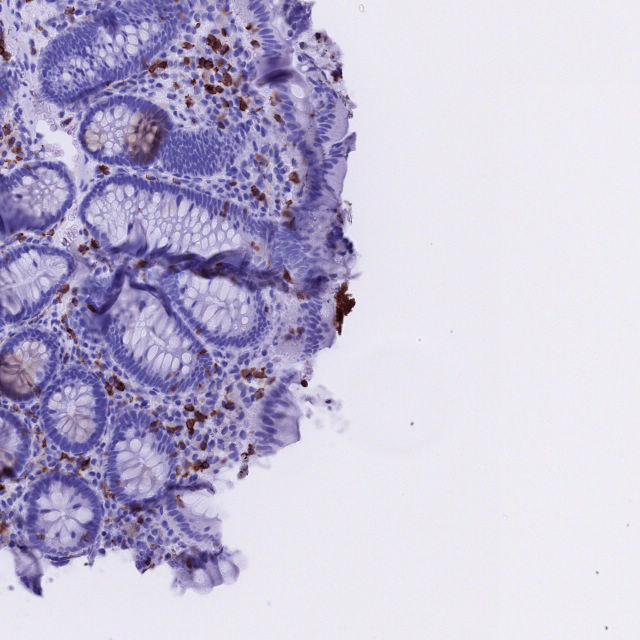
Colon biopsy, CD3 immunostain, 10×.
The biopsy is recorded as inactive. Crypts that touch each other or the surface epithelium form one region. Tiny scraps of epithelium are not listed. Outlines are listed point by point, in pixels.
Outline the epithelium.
(0, 65) (0, 124) (17, 101) (23, 87) (21, 73) (11, 67)
(184, 0) (128, 0) (71, 28) (42, 53) (36, 73) (35, 105) (53, 109) (77, 106) (102, 88) (147, 70) (153, 57) (169, 46) (189, 17)
(78, 135) (84, 151) (98, 162) (157, 164) (181, 175) (213, 176) (244, 158) (254, 141) (255, 127) (245, 120) (214, 127) (183, 128) (157, 104) (137, 96) (119, 95) (90, 109)
(233, 0) (259, 81) (303, 164) (301, 201) (272, 221) (173, 183) (105, 178) (83, 199) (79, 216) (104, 251) (129, 262) (89, 278) (79, 295) (100, 338) (138, 384) (186, 393) (207, 385) (213, 364) (184, 321) (210, 345) (257, 344) (272, 324) (263, 286) (283, 277) (292, 302) (276, 337) (286, 367) (258, 408) (249, 447) (255, 457) (271, 457) (297, 439) (299, 392) (341, 326) (332, 295) (356, 257) (342, 208) (354, 139) (342, 89) (314, 61) (294, 60) (274, 0)
(67, 251) (31, 244) (0, 259) (0, 329) (32, 319) (68, 285) (76, 269)
(63, 164) (39, 161) (0, 178) (0, 237) (19, 232) (42, 233) (63, 219) (76, 196) (76, 184)
(9, 339) (0, 350) (0, 393) (15, 402) (40, 397) (43, 426) (65, 451) (90, 451) (105, 428) (112, 427) (104, 467) (112, 494) (130, 509) (164, 509) (197, 545) (172, 564) (179, 582) (209, 590) (236, 578) (239, 567) (223, 544) (219, 518) (189, 501) (211, 498) (217, 490) (207, 481) (180, 477) (176, 444) (159, 420) (133, 408) (110, 417) (98, 377) (83, 368) (68, 369) (54, 379) (59, 344) (46, 330) (28, 328)
(4, 409) (0, 409) (0, 483) (15, 478) (31, 453) (32, 443) (26, 424)
(63, 471) (44, 475) (25, 497) (26, 541) (15, 556) (14, 572) (40, 597) (43, 564) (60, 566) (94, 545) (105, 516) (99, 494) (82, 477)
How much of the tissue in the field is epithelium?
About 60%.